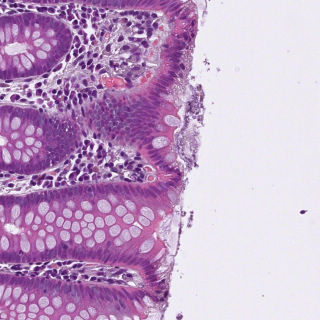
Colon biopsy, H&E, 10×.
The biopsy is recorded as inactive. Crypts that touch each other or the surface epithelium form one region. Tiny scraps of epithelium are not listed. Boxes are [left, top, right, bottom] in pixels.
Epithelium:
[0, 105, 81, 175]
[0, 12, 71, 82]
[0, 0, 199, 319]
Epithelium makes up about 65% of the tissue, in 3 regions, 3 cut by the border.